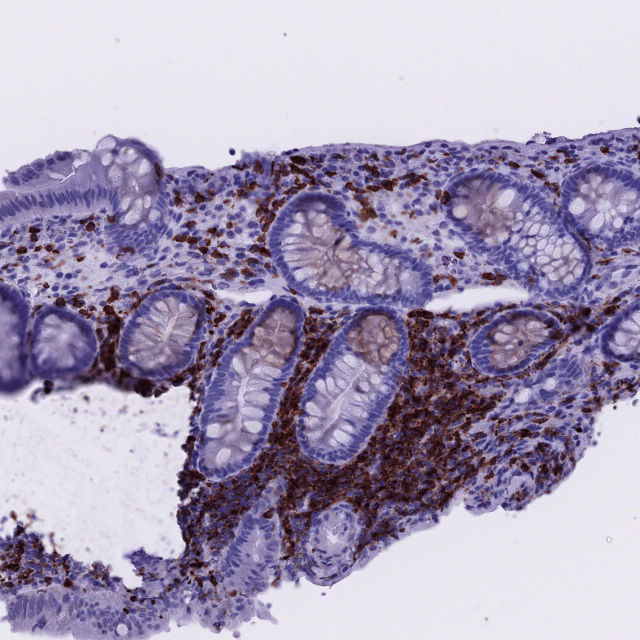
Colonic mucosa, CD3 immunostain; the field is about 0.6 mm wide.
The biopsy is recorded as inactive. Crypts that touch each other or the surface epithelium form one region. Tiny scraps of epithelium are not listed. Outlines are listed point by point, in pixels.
Epithelium makes up about 40% of the tissue, in 12 regions, 5 cut by the border.
Epithelium:
(161, 160) (143, 142) (114, 135) (91, 150) (57, 151) (9, 176) (0, 192) (0, 229) (33, 216) (104, 211) (109, 253) (144, 257) (168, 226)
(306, 193) (280, 213) (269, 234) (273, 260) (297, 292) (368, 305) (333, 339) (297, 410) (307, 457) (337, 463) (363, 446) (403, 380) (409, 336) (383, 304) (425, 305) (434, 275) (409, 251) (363, 238) (338, 199)
(639, 178) (593, 163) (566, 180) (557, 207) (505, 174) (472, 172) (448, 187) (445, 214) (471, 250) (502, 267) (527, 292) (558, 301) (576, 293) (590, 275) (590, 241) (610, 248) (639, 245)
(0, 284) (0, 395) (16, 392) (31, 380) (25, 363) (24, 334) (30, 305) (20, 292) (9, 285)
(52, 304) (39, 313) (29, 340) (30, 359) (39, 375) (65, 381) (83, 373) (91, 364) (97, 340) (89, 322) (60, 305)
(192, 294) (160, 290) (138, 305) (119, 344) (119, 358) (142, 378) (173, 379) (192, 361) (206, 320) (205, 308)
(292, 300) (270, 302) (218, 364) (195, 440) (197, 466) (207, 476) (237, 472) (265, 442) (303, 336) (305, 314)
(557, 322) (532, 310) (505, 314) (476, 335) (470, 344) (471, 356) (477, 366) (488, 374) (505, 376) (514, 373) (559, 340) (560, 327)
(583, 361) (567, 356) (554, 362) (532, 383) (528, 401) (547, 404) (575, 391) (586, 375)
(639, 299) (625, 308) (601, 337) (601, 351) (610, 360) (639, 364)
(287, 482) (273, 478) (213, 572) (169, 574) (125, 593) (76, 588) (22, 594) (7, 603) (4, 619) (16, 632) (75, 639) (147, 639) (171, 622) (197, 623) (215, 634) (227, 630) (236, 639) (239, 624) (254, 617) (278, 623) (272, 603) (258, 596) (267, 591) (279, 557) (278, 508)
(351, 507) (341, 505) (332, 508) (313, 529) (311, 550) (316, 565) (323, 570) (333, 571) (340, 568) (354, 552) (360, 521)